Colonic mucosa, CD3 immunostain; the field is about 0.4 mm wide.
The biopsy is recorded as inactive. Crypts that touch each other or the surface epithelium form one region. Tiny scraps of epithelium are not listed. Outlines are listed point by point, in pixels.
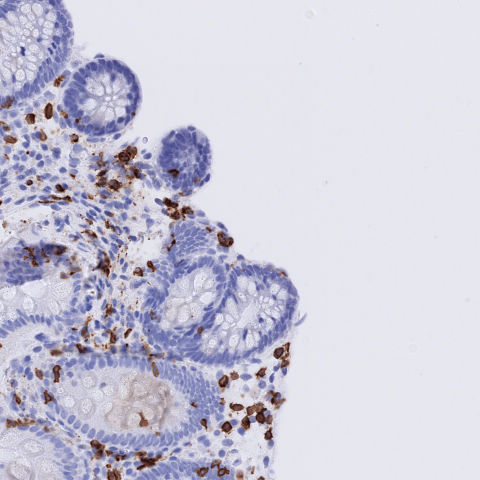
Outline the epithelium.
61,0 0,2 0,110 40,93 72,58 73,23
115,60 91,61 81,67 64,95 74,128 91,140 123,130 142,102 137,77
59,243 14,236 0,243 0,381 4,355 19,336 77,329 94,302 77,258; excluding 49,281 50,283 43,288 44,291 41,293 41,295 38,298 36,297 30,298 33,306 31,308 25,308 23,306 23,299 28,295 20,287 27,282
174,224 150,266 141,314 148,337 195,364 231,367 255,361 293,330 299,294 286,273 260,263 228,270 205,225
192,128 167,137 158,159 165,180 173,189 182,192 201,186 212,160 209,140
40,376 48,408 102,444 174,446 225,412 220,393 199,373 132,354 85,349; excluding 121,370 123,372 122,377 129,381 128,392 120,406 113,407 103,415 102,426 95,423 96,404 92,404 87,409 83,408 81,400 77,400 71,406 66,404 65,400 70,393 83,386 86,380 91,381 88,387 91,391 101,391 109,386 109,380 106,377 101,378 100,374 109,370
0,389 0,448 12,454 0,459 0,479 82,479 82,459 70,441 41,420 11,413
127,479 238,479 226,466 185,458 161,463
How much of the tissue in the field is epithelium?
About 55%.